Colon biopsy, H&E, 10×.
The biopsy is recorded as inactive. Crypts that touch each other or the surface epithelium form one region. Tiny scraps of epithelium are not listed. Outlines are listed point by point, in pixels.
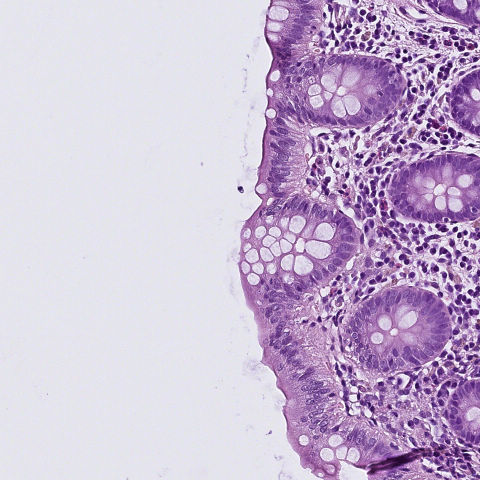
Epithelium:
270,0 264,35 271,63 255,189 261,201 243,227 238,268 262,358 285,397 288,439 302,463 323,479 337,479 342,461 365,470 367,479 432,479 353,418 348,397 297,331 305,296 348,263 359,241 351,218 301,186 307,134 313,128 375,124 397,104 405,80 380,58 314,53 322,0
423,0 437,13 461,24 479,28 479,0
479,68 467,75 449,94 451,116 455,123 468,133 478,137
479,158 444,153 415,162 394,177 390,199 400,214 414,221 475,220 479,217
434,294 415,287 391,287 375,294 343,327 339,339 343,354 363,371 377,375 434,359 452,329 445,305
472,380 453,393 445,417 460,438 479,446 479,380
Epithelium makes up about 50% of the tissue, in 6 regions, 5 cut by the border.